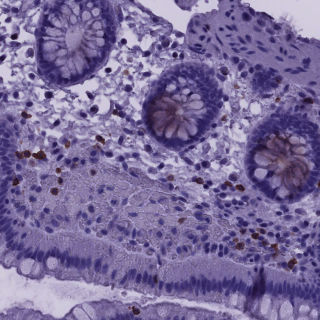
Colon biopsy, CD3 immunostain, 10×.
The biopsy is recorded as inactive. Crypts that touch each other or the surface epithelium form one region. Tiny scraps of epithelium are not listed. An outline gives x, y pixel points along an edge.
Epithelium:
0,118 0,267 32,283 53,280 106,292 62,315 16,304 0,310 0,319 319,319 319,232 317,265 294,275 212,257 170,261 77,232 46,234 32,227 11,204 20,130
108,0 55,0 45,8 35,37 38,70 48,83 57,87 82,83 109,59 118,25
197,62 179,64 164,72 142,106 142,120 148,133 166,149 180,150 197,144 220,113 221,89 213,72
280,107 252,128 245,169 263,196 277,204 293,204 314,192 319,182 319,128 300,111
273,67 261,67 253,74 250,85 255,93 265,95 280,86 283,77 279,71
Epithelium makes up about 40% of the tissue, in 5 regions, 3 cut by the border.